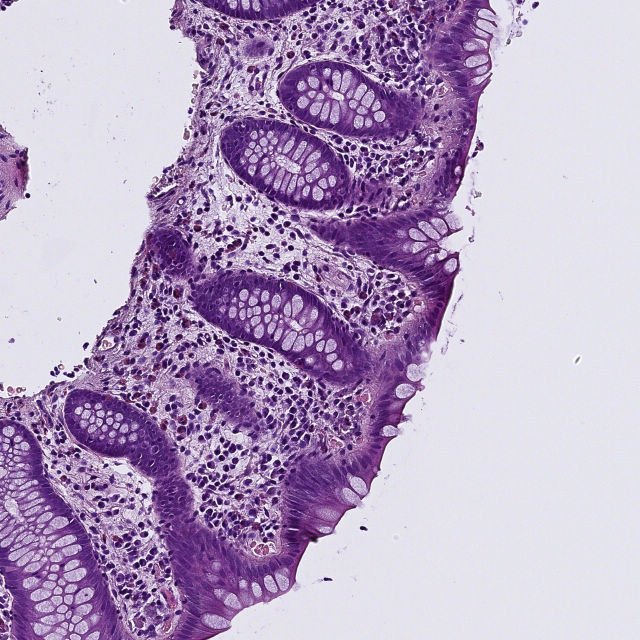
Colonic mucosa, H&E; the field is about 0.6 mm wide.
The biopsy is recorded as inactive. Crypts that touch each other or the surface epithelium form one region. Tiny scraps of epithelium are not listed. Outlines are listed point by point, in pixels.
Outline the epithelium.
490,0 462,0 460,13 431,49 449,88 446,144 424,184 420,207 387,219 321,218 310,225 323,241 397,271 413,286 416,308 394,341 365,348 316,295 273,276 227,271 190,286 196,311 231,337 274,350 318,380 340,387 371,380 376,386 364,443 341,457 305,459 286,481 279,543 271,555 246,555 202,525 178,453 148,416 94,390 77,389 68,396 64,418 77,441 99,455 126,460 153,486 154,509 181,603 175,628 161,639 209,639 224,632 244,609 292,590 309,544 330,535 369,494 386,448 406,420 406,405 421,385 413,371 420,372 461,269 458,254 446,250 443,242 463,228 451,203 470,156 479,100 492,76 493,34 483,26 494,22
195,0 231,18 255,22 281,19 322,0
222,133 220,150 225,161 270,199 307,212 327,212 361,200 343,161 325,142 293,125 244,118
278,89 284,106 305,123 354,139 408,133 423,111 415,95 385,88 343,61 299,66
148,235 147,245 169,276 185,280 194,275 194,256 190,245 179,232 170,228 158,228
186,375 185,379 197,399 239,431 252,431 259,427 255,405 221,370 201,367
1,421 0,571 12,595 12,639 136,639 119,619 85,528 51,483 36,438 16,421
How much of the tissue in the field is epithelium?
About 45%.